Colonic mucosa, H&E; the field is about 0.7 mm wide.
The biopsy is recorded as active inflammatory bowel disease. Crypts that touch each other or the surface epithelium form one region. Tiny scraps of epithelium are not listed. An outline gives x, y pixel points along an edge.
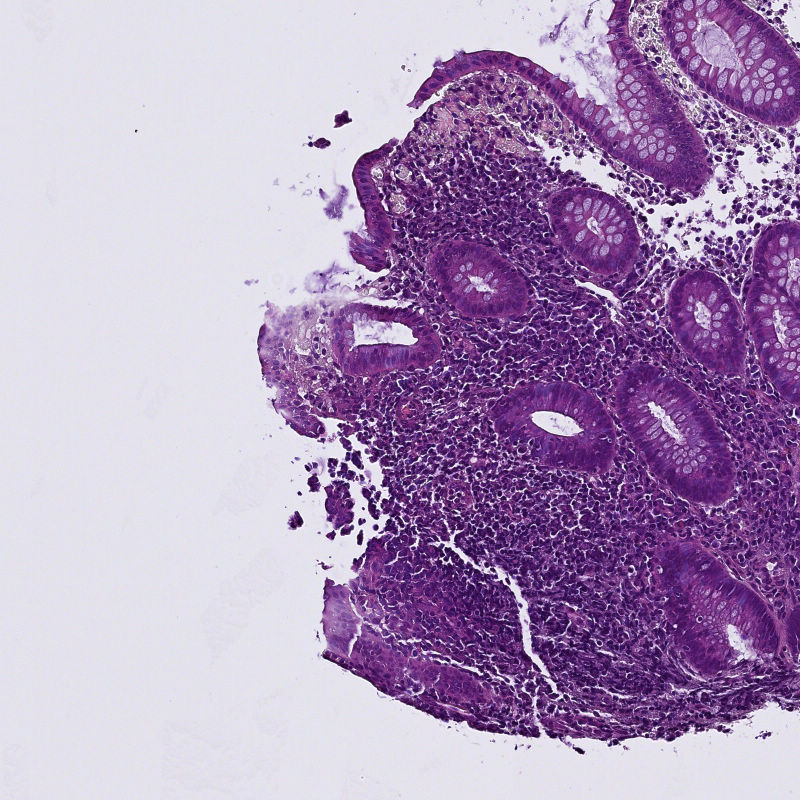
Epithelium:
(710, 176) (700, 135) (630, 34) (632, 0) (611, 0) (605, 41) (617, 74) (613, 106) (580, 96) (572, 82) (503, 50) (463, 51) (438, 61) (414, 98) (418, 108) (447, 84) (476, 72) (518, 75) (542, 91) (599, 147) (633, 169) (686, 192) (699, 191)
(668, 0) (660, 15) (667, 48) (698, 88) (768, 125) (799, 120) (799, 59) (740, 0); excluding (702, 22) (713, 23) (730, 40) (740, 63) (738, 67) (714, 65) (698, 50) (697, 34)
(396, 138) (362, 156) (352, 173) (356, 197) (363, 211) (363, 223) (350, 236) (349, 251) (357, 263) (375, 273) (388, 263) (388, 247) (393, 235) (379, 190) (372, 179) (372, 169) (390, 155) (398, 144)
(435, 252) (430, 270) (443, 293) (464, 313) (498, 317) (518, 314) (525, 307) (528, 288) (521, 274) (477, 242) (450, 242)
(558, 193) (550, 203) (549, 213) (570, 254) (599, 273) (626, 270) (636, 258) (640, 242) (637, 226) (627, 208) (610, 194) (589, 187) (573, 187)
(786, 221) (756, 245) (747, 315) (764, 371) (799, 406) (799, 224)
(267, 300) (262, 305) (266, 309) (263, 322) (258, 328) (256, 346) (261, 375) (269, 387) (277, 389) (277, 396) (270, 403) (293, 431) (303, 437) (318, 439) (325, 434) (326, 428) (299, 394) (295, 371) (290, 362) (297, 311) (289, 306) (282, 310)
(329, 323) (331, 348) (339, 364) (357, 376) (423, 367) (440, 353) (431, 325) (408, 307) (350, 300); excluding (356, 329) (372, 327) (375, 324) (400, 324) (410, 330) (415, 341) (411, 344) (389, 342) (359, 344) (356, 342)
(491, 409) (501, 436) (549, 466) (594, 474) (611, 463) (614, 425) (599, 400) (574, 385) (537, 382) (513, 390); excluding (533, 414) (536, 412) (560, 414) (564, 417) (570, 418) (580, 430) (571, 435) (550, 432) (533, 421)
(628, 370) (616, 391) (617, 414) (652, 471) (692, 502) (726, 500) (735, 470) (726, 439) (690, 388) (660, 369) (638, 364)
(688, 273) (669, 294) (674, 332) (684, 349) (705, 366) (736, 374) (746, 356) (736, 301) (716, 275) (705, 270)
(328, 485) (326, 488) (327, 498) (324, 502) (326, 516) (330, 521) (339, 525) (351, 523) (354, 519) (353, 505) (347, 489) (334, 484)
(326, 580) (322, 627) (332, 652) (380, 687) (408, 689) (431, 702) (461, 707) (484, 702) (486, 692) (467, 674) (432, 662) (411, 663) (392, 650) (356, 616) (351, 606) (351, 593) (331, 579)
(658, 553) (656, 579) (667, 597) (672, 633) (701, 673) (712, 676) (733, 666) (738, 652) (730, 643) (729, 626) (757, 652) (774, 654) (784, 641) (799, 653) (799, 609) (786, 620) (782, 637) (763, 600) (700, 546) (676, 541)
Epithelium makes up about 30% of the tissue, in 14 regions, 4 cut by the border.